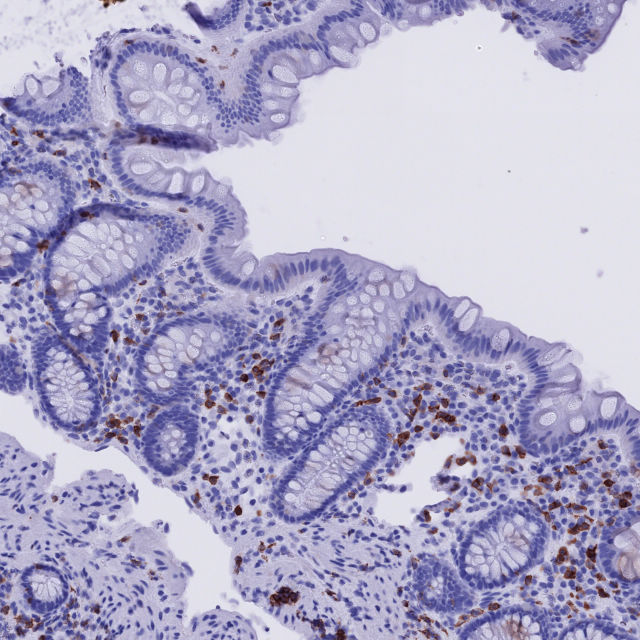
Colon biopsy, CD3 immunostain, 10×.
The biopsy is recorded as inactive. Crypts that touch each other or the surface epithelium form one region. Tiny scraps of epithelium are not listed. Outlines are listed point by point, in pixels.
Epithelium makes up about 50% of the tissue, in 10 regions, 7 cut by the border.
Epithelium:
0,97 7,112 31,125 92,129 106,141 107,165 126,192 186,210 139,211 103,202 77,209 79,188 65,167 42,159 3,170 0,145 0,279 23,274 49,244 45,303 61,333 40,340 32,360 42,408 60,428 83,432 100,417 102,389 89,361 114,335 110,299 202,243 208,274 240,295 161,325 136,354 139,394 166,407 143,436 143,455 155,471 175,475 197,453 201,430 187,404 194,374 241,349 265,299 314,280 317,301 273,379 262,422 263,448 272,461 301,453 270,497 287,523 319,517 384,458 392,424 379,407 354,407 325,422 384,369 413,329 428,322 461,355 514,361 527,376 524,396 515,399 515,426 529,452 547,455 586,437 615,434 639,476 639,410 614,390 587,390 579,368 564,363 571,351 563,343 485,317 469,297 449,296 411,269 333,248 262,259 240,251 248,221 230,186 205,169 165,169 139,151 126,155 129,147 144,145 167,163 183,162 185,152 195,159 219,142 227,147 266,138 295,124 299,84 278,79 275,66 299,81 345,64 333,48 354,56 379,39 383,25 429,26 482,0 330,0 300,27 250,44 230,69 200,62 159,38 129,38 109,55 117,118 108,126 98,109 96,80 72,65 56,77 28,75 20,94; excluding 106,223 110,232 105,241 99,240 96,243 96,248 99,252 91,259 84,260 80,256 69,253 64,247 69,237 78,233 79,226 82,223 86,222 96,226 100,223; excluding 200,122 193,128 182,124 163,125 156,114 156,109 150,101 134,102 130,99 130,95 138,90 150,91 152,88 166,91 170,85 181,84 182,88 180,92 172,98 177,105 176,113 182,118 196,113
249,0 228,0 223,6 214,7 208,14 193,4 189,8 189,13 205,36 222,40 241,29 249,8
512,1 551,31 539,46 544,59 560,70 575,70 605,43 628,0
0,346 0,390 6,394 14,395 25,388 27,371 24,367 22,354 10,345
537,513 514,504 476,524 459,550 463,579 479,590 498,589 534,567 550,539 550,530
639,508 607,522 598,545 605,572 624,585 639,585 639,536 632,529 639,522
28,566 20,577 20,588 29,607 37,613 49,613 62,606 70,595 69,582 64,574 49,564 37,563
418,567 414,574 414,588 418,600 429,610 440,615 452,615 470,603 469,594 456,578 451,565 432,559
553,625 543,610 516,605 473,621 459,639 554,639
557,639 637,639 617,626 595,619 572,623